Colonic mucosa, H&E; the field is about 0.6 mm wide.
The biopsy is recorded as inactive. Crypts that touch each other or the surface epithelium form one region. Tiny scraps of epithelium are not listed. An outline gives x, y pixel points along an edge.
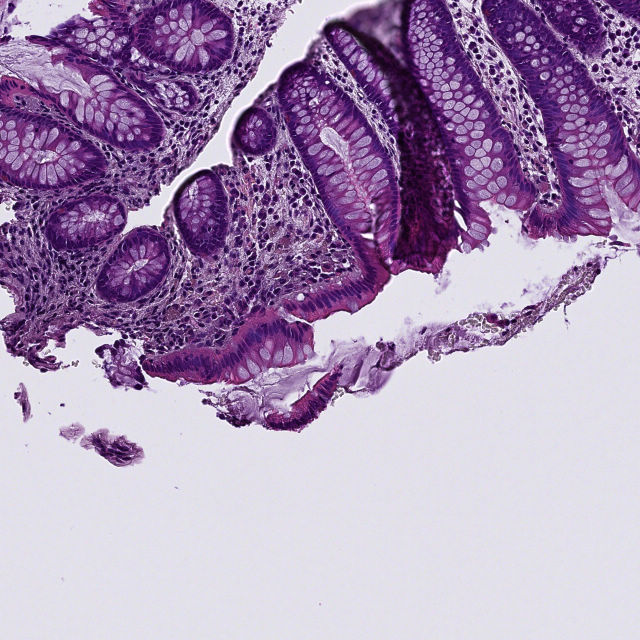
Epithelium makes up about 55% of the tissue, in 10 regions, 4 cut by the border.
Epithelium:
(229, 16) (204, 0) (165, 0) (132, 23) (128, 0) (91, 0) (90, 18) (78, 15) (47, 34) (32, 34) (29, 41) (49, 54) (52, 66) (70, 75) (62, 76) (56, 87) (35, 74) (21, 78) (0, 71) (0, 179) (37, 193) (58, 194) (105, 174) (106, 159) (94, 143) (50, 115) (26, 110) (23, 102) (28, 99) (47, 103) (80, 129) (121, 150) (155, 149) (165, 134) (162, 121) (118, 78) (114, 65) (140, 77) (139, 86) (164, 107) (186, 114) (198, 102) (191, 84) (143, 78) (149, 73) (207, 74) (220, 68) (236, 40)
(620, 119) (584, 65) (519, 0) (483, 0) (493, 37) (542, 114) (561, 195) (556, 207) (546, 209) (540, 190) (521, 169) (512, 134) (465, 54) (444, 0) (404, 0) (399, 26) (403, 65) (372, 35) (334, 25) (326, 32) (329, 45) (388, 126) (404, 137) (430, 219) (420, 244) (400, 243) (398, 177) (375, 129) (324, 71) (300, 61) (283, 72) (276, 97) (328, 216) (354, 249) (350, 272) (296, 292) (221, 349) (188, 346) (129, 362) (122, 349) (106, 364) (107, 379) (115, 388) (137, 391) (148, 386) (147, 377) (237, 386) (270, 370) (304, 364) (317, 356) (317, 321) (370, 304) (393, 276) (408, 270) (434, 273) (452, 250) (484, 245) (493, 230) (485, 204) (516, 212) (524, 231) (537, 240) (606, 235) (614, 226) (607, 189) (639, 214) (639, 159)
(252, 106) (237, 120) (231, 141) (238, 150) (258, 157) (273, 149) (278, 132) (267, 111)
(537, 0) (552, 25) (580, 52) (593, 57) (603, 50) (606, 35) (589, 0)
(604, 0) (616, 11) (639, 23) (639, 0)
(125, 206) (116, 197) (104, 193) (77, 197) (52, 212) (44, 233) (54, 247) (63, 251) (90, 249) (111, 241) (124, 230) (128, 221)
(159, 233) (140, 227) (114, 250) (97, 276) (96, 290) (102, 298) (128, 304) (159, 287) (172, 265) (168, 244)
(204, 169) (179, 187) (172, 200) (172, 212) (178, 231) (194, 255) (209, 258) (224, 245) (230, 216) (228, 198) (220, 177) (214, 171)
(343, 367) (335, 364) (311, 390) (292, 405) (290, 413) (277, 411) (270, 413) (266, 418) (267, 428) (279, 432) (291, 432) (304, 428) (326, 409) (337, 391)
(85, 438) (87, 447) (92, 445) (100, 455) (116, 466) (130, 464) (142, 455) (142, 450) (134, 443) (128, 442) (124, 436) (119, 436) (112, 441) (108, 440) (107, 432) (104, 430)